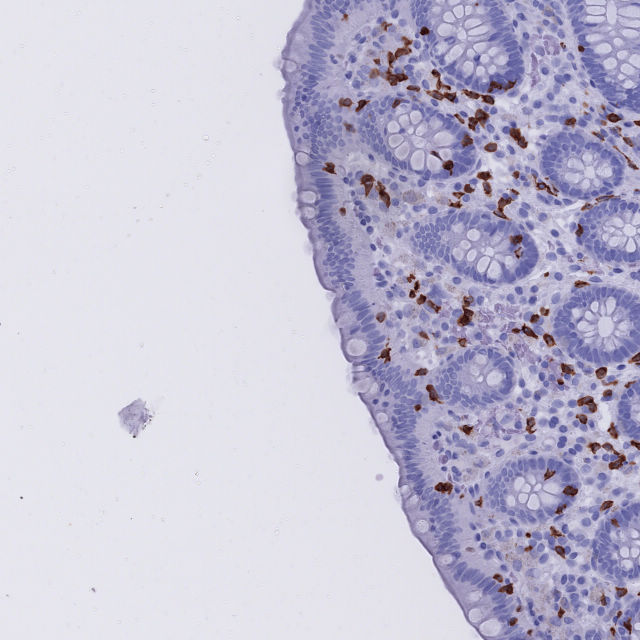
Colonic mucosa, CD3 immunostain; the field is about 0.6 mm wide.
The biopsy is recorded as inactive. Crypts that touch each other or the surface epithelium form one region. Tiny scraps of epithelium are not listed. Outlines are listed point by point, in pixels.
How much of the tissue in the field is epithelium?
About 55%.
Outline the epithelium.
304,0 279,58 279,101 292,152 295,209 315,275 330,298 350,382 397,466 408,528 481,639 537,639 513,588 471,545 465,506 431,451 434,412 447,407 480,414 515,391 516,370 492,346 471,347 427,371 392,345 386,328 397,322 377,299 371,247 349,216 341,175 351,157 363,156 425,182 446,183 471,173 479,158 471,132 440,108 398,92 361,99 341,65 348,35 376,18 405,20 446,75 472,92 503,96 523,83 527,71 504,0
563,0 579,60 596,90 613,108 639,115 639,0
394,230 395,240 415,255 486,287 525,280 541,259 539,245 525,228 480,209 451,208 433,217 407,219
540,149 538,166 547,183 572,199 610,192 626,176 627,164 623,157 580,130 558,131
577,213 574,237 593,261 616,267 639,264 639,201 614,197
575,289 551,318 552,333 573,358 596,367 619,365 637,355 639,295 614,284 586,284
639,377 624,386 615,405 615,420 626,438 639,444
581,479 574,466 555,455 511,458 488,476 480,506 499,519 544,526 576,504
639,500 616,508 599,524 591,543 596,572 614,584 639,582
639,597 629,604 623,614 615,620 611,639 639,639